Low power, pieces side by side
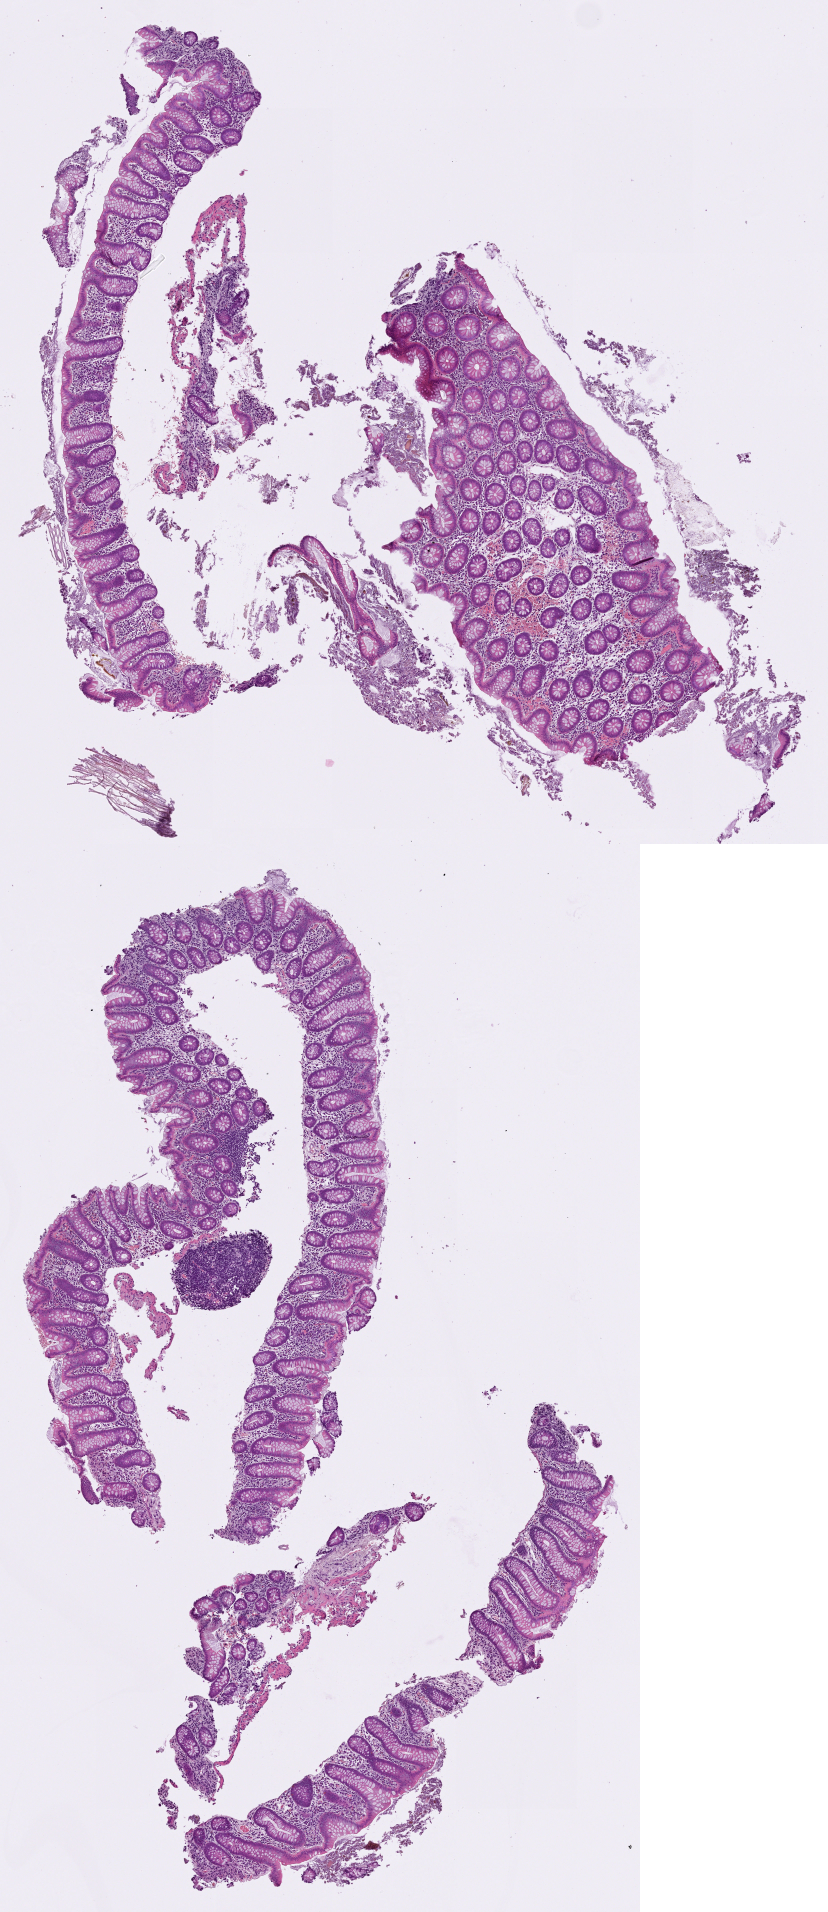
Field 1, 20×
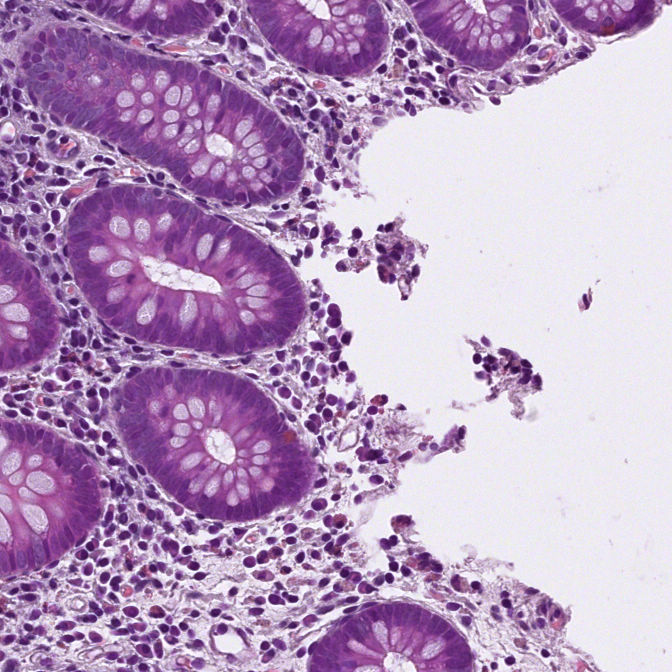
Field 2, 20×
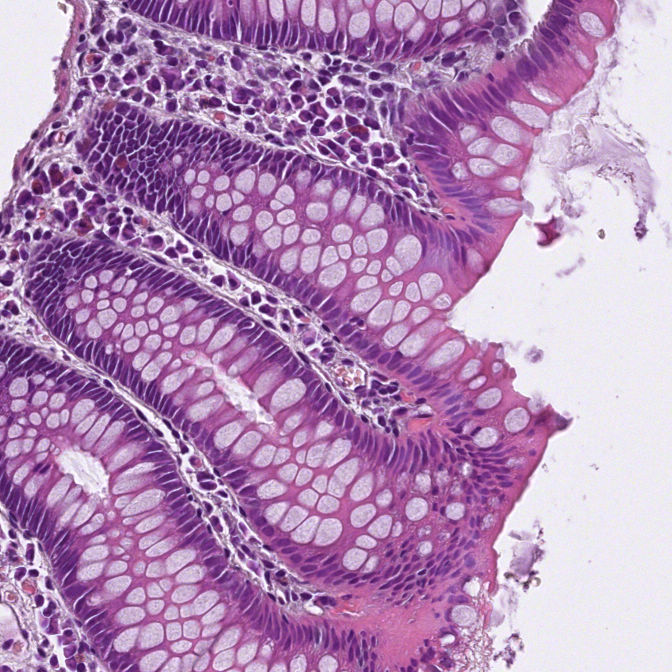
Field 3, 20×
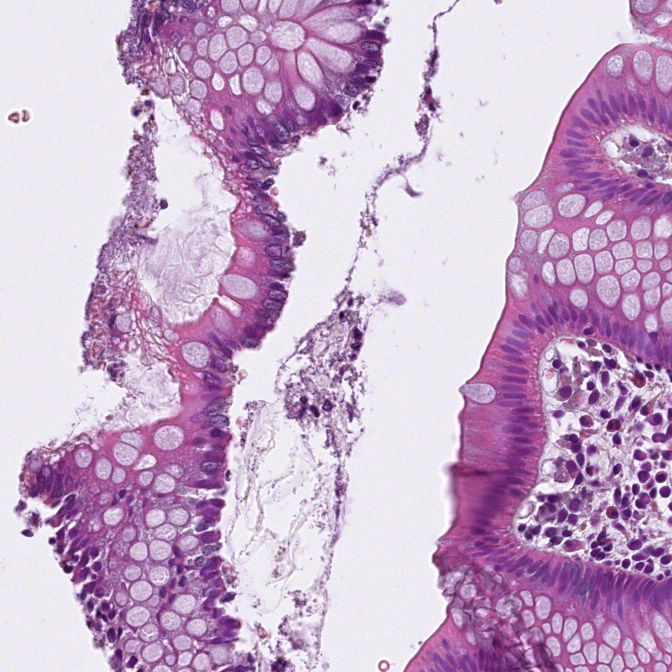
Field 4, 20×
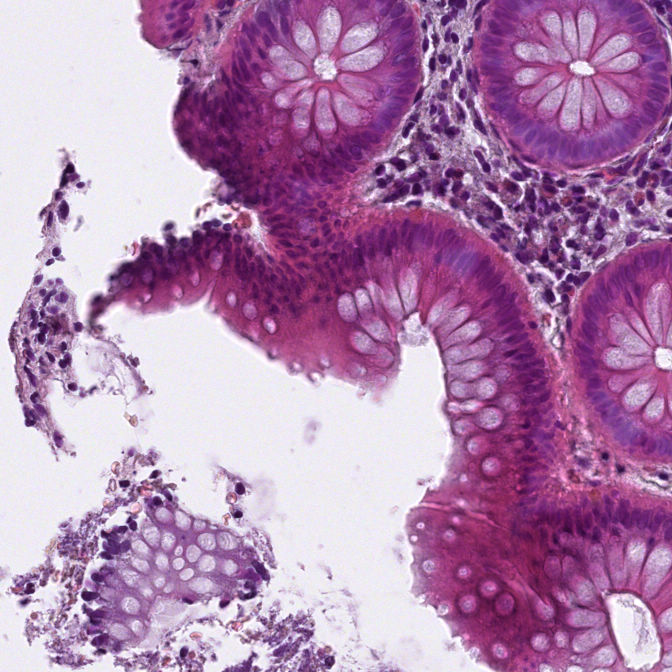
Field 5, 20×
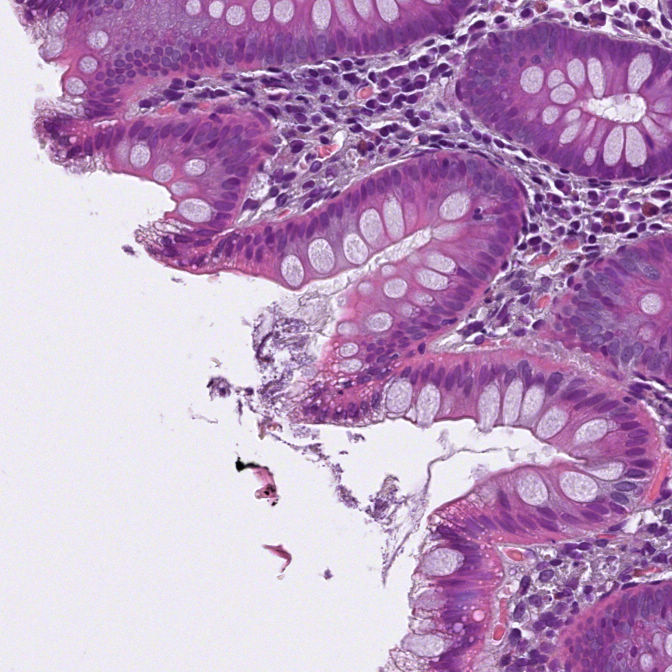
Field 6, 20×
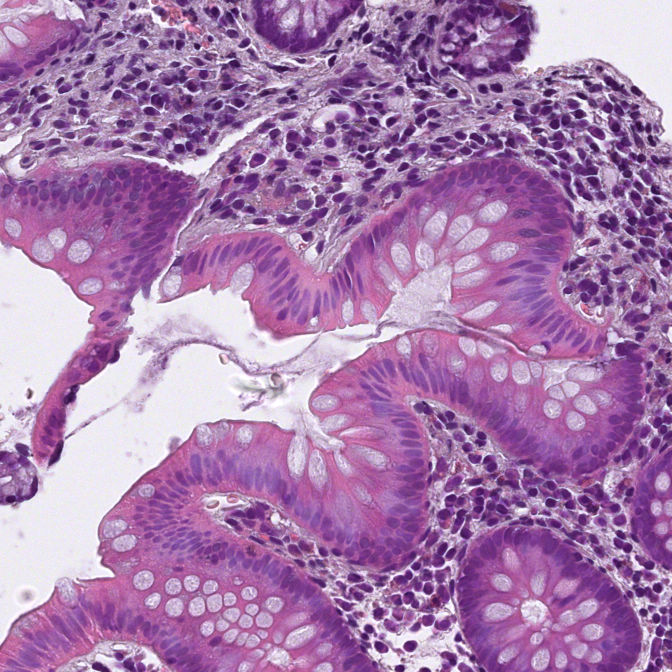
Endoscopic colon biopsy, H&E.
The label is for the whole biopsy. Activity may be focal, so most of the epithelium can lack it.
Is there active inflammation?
Inactive: the epithelium is free of neutrophils.